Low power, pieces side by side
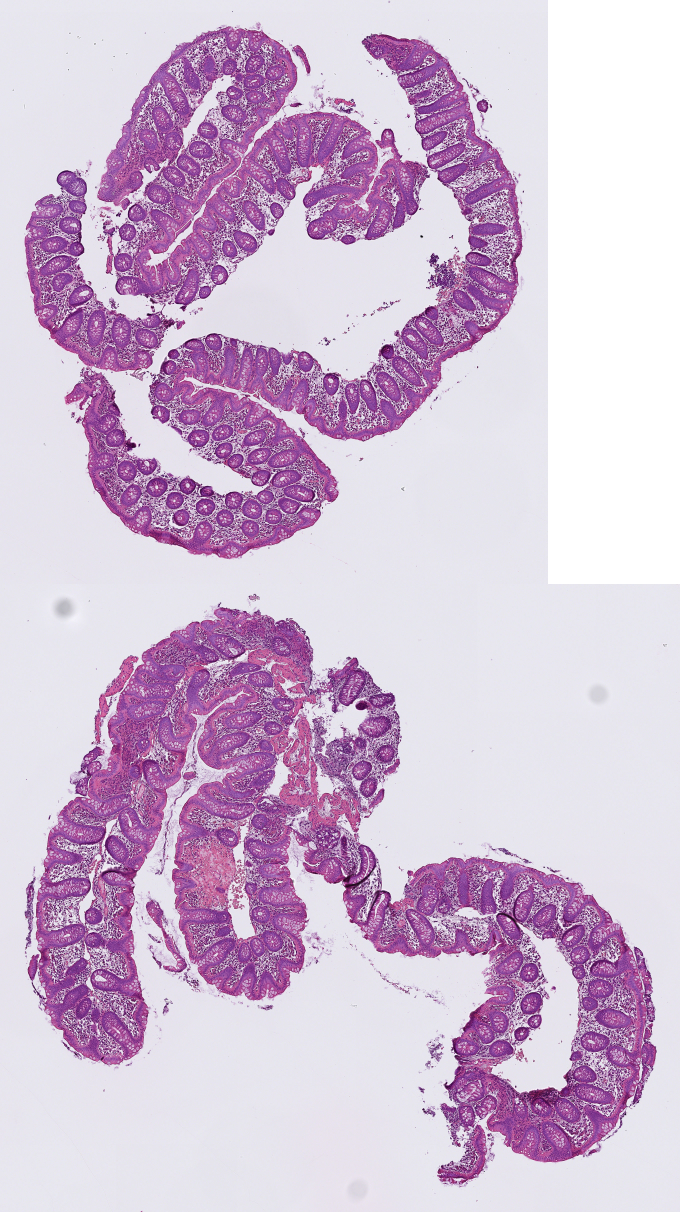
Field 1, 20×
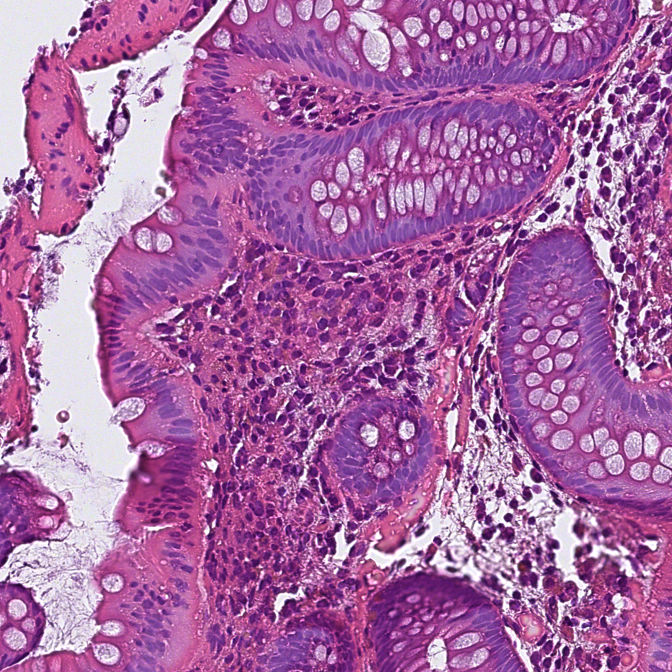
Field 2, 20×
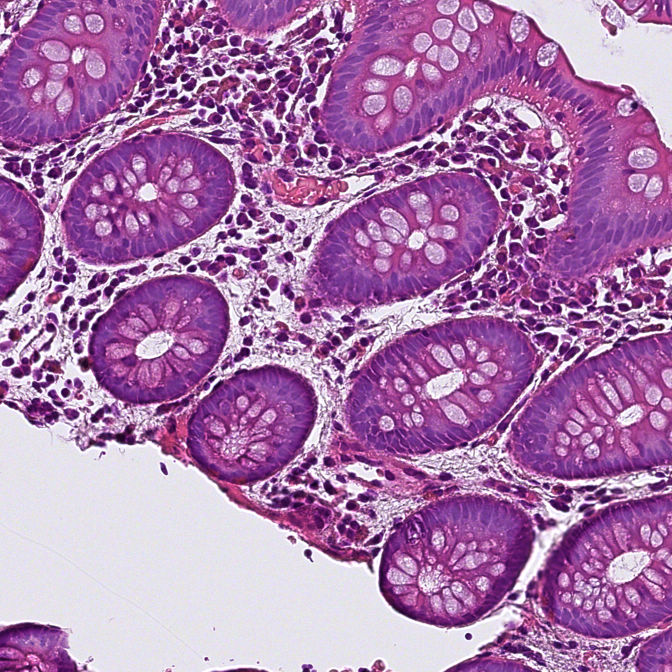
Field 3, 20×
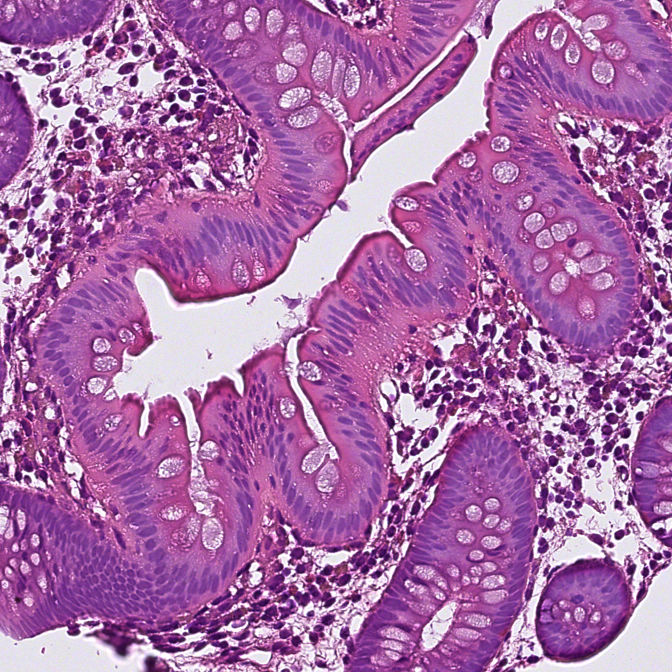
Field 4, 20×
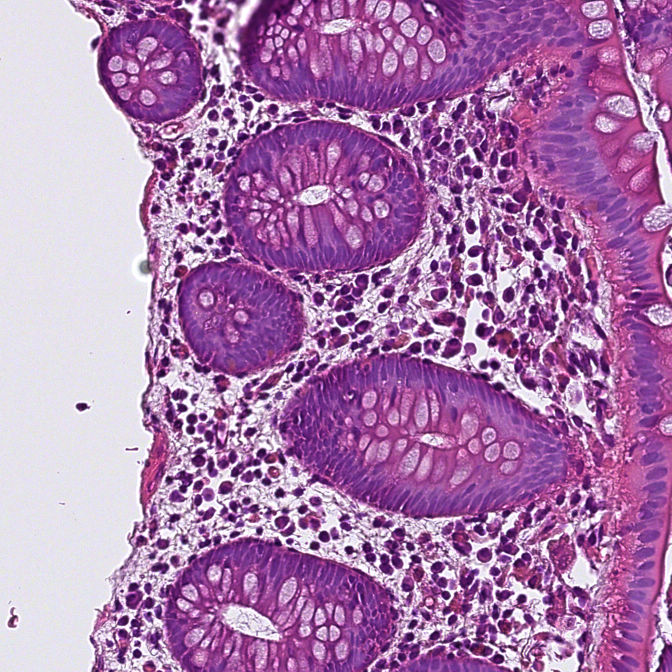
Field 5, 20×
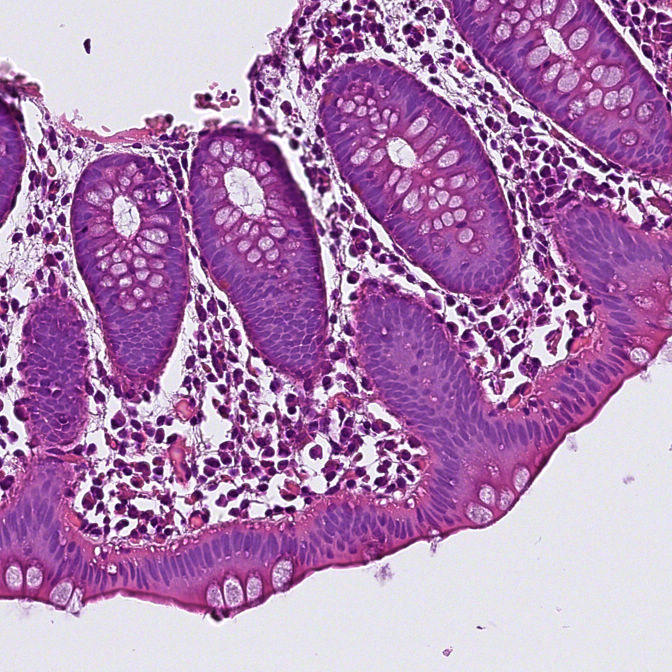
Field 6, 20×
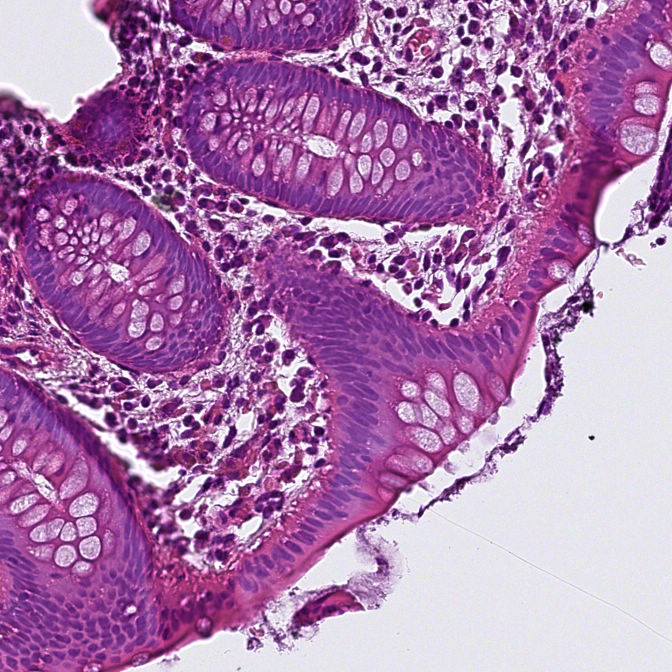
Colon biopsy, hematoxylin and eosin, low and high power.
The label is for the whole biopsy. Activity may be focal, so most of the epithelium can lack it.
No active colitis: no neutrophils within the epithelium.